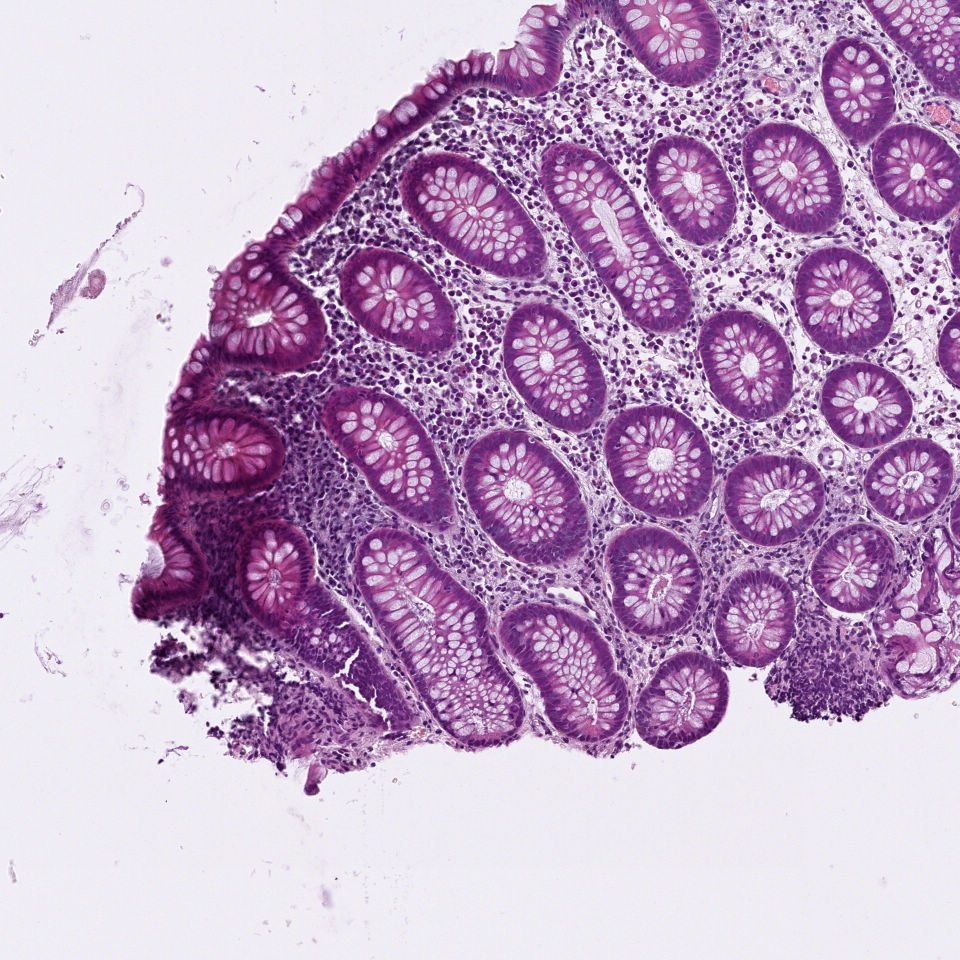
Colonic mucosa, H&E; the field is about 0.9 mm wide.
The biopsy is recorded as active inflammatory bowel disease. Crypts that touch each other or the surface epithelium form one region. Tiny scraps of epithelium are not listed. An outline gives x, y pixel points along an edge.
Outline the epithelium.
704,0 564,0 562,9 556,3 534,5 521,21 520,35 526,42 496,56 473,51 456,61 444,59 438,72 416,87 415,96 401,99 314,172 307,191 288,205 288,223 275,224 220,276 208,334 181,370 163,435 162,503 149,533 164,567 157,575 145,576 134,590 132,610 138,618 171,613 202,594 206,569 188,532 190,504 257,492 283,467 286,450 273,427 219,409 207,398 228,369 261,367 284,373 319,353 327,327 309,289 290,272 295,247 334,215 388,151 458,93 472,87 524,97 548,91 561,73 567,39 587,20 606,22 658,79 683,88 702,83 718,65 722,49 717,20
746,140 743,161 748,183 778,224 801,235 834,225 845,196 838,168 826,147 790,123 769,123
847,38 825,56 822,93 838,130 853,142 864,144 893,116 896,95 886,61 862,40
862,0 924,78 959,101 959,0
894,126 875,148 876,188 895,212 916,222 939,220 959,204 959,157 930,130 914,124
353,257 342,272 340,289 357,321 378,337 422,356 443,357 457,340 457,319 432,277 394,251 370,250
414,163 402,186 404,204 446,248 506,279 531,278 543,270 548,258 541,233 492,172 453,154 423,156
552,148 542,163 545,193 622,311 644,329 677,330 692,310 690,291 634,192 598,154; excluding 595,200 606,202 614,213 615,219 617,221 617,228 620,232 621,238 629,250 627,254 620,254 608,238 606,230 593,210 593,203
665,138 648,158 649,189 681,237 698,245 711,243 727,233 735,218 733,186 707,146 684,136
820,249 803,263 795,283 795,301 804,329 814,342 833,353 854,355 877,346 894,320 891,291 882,273 852,250
527,304 511,318 504,337 509,378 542,419 568,432 584,430 606,403 600,363 568,316 551,305
717,314 699,340 715,396 731,413 746,420 762,421 781,413 794,393 794,361 778,331 749,312
832,372 822,389 821,411 844,442 872,448 891,442 906,429 914,408 897,376 864,362
959,313 945,327 937,349 942,369 959,387
334,394 326,407 328,431 373,490 408,519 446,533 455,515 452,488 417,419 373,389
480,440 465,463 464,484 483,529 521,562 538,567 570,562 585,546 590,528 576,480 525,433 502,430; excluding 505,489 510,480 520,480 530,487 531,493 525,499 512,500 505,495
623,412 604,447 621,495 653,516 682,519 696,513 708,499 715,466 698,427 672,407; excluding 652,450 657,448 670,450 673,455 671,464 664,470 654,470 649,465 648,460 649,454
794,456 753,457 730,474 723,504 745,539 765,547 785,543 805,532 822,512 822,478 813,465
930,440 912,438 898,443 867,472 866,495 883,516 900,523 922,518 948,494 953,464 945,450
959,496 951,528 942,525 930,531 916,570 893,588 874,617 882,671 907,699 933,693 959,677
253,529 238,567 238,588 253,616 291,655 335,682 370,721 394,731 410,728 412,710 354,620 316,577 304,537 282,522
370,534 353,566 356,582 433,717 473,750 511,741 525,705 491,644 485,607 415,537 389,529
514,609 500,638 535,682 555,728 588,745 614,736 629,709 629,690 592,623 552,605
630,528 614,539 606,555 614,587 613,609 624,626 639,636 657,638 675,632 688,622 701,597 703,576 698,560 682,540 665,530
749,569 723,594 715,631 730,658 759,669 779,657 794,636 796,604 783,578 767,569
866,523 850,525 834,534 818,552 811,568 812,585 819,596 833,608 849,614 873,608 895,570 896,552 883,530
707,656 694,652 675,655 660,667 642,693 635,721 637,731 650,745 661,750 678,749 708,735 720,723 730,696 729,682
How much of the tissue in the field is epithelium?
About 50%.